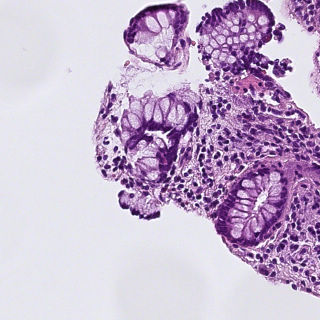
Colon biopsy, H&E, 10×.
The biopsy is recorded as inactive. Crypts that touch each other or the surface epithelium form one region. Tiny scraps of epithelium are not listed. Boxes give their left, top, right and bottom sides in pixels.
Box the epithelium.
left=116, top=92, right=199, bottom=187
left=124, top=3, right=189, bottom=65
left=197, top=0, right=276, bottom=75
left=216, top=163, right=293, bottom=248
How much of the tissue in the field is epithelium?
About 35%.